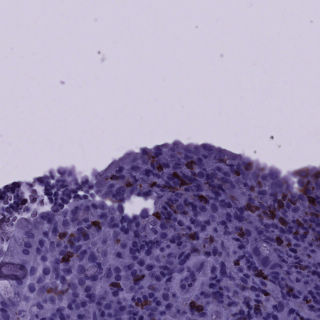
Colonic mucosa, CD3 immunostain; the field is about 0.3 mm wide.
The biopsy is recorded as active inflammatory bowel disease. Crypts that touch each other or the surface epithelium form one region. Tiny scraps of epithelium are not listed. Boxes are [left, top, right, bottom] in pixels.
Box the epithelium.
[0, 217, 45, 319]
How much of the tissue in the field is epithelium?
About 5%.